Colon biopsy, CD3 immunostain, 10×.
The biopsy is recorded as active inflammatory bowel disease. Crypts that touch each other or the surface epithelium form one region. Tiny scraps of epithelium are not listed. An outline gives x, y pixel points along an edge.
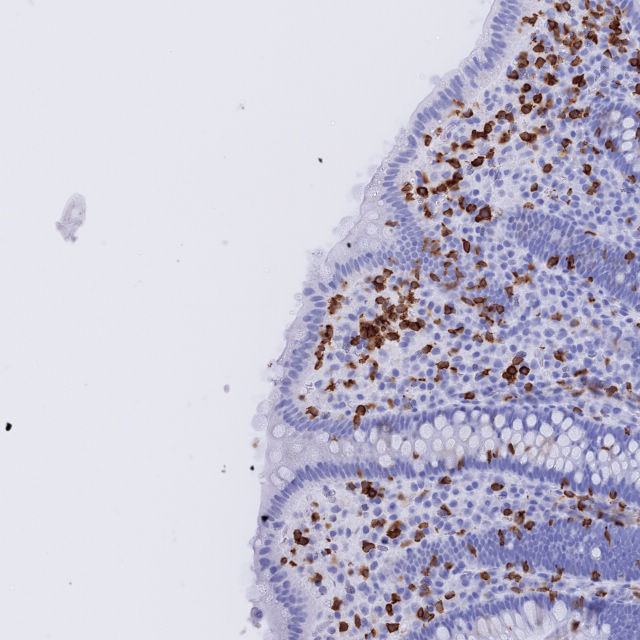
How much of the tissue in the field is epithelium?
About 45%.
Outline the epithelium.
536,0 493,0 474,50 448,75 435,79 363,189 358,213 340,222 347,228 327,252 313,254 297,295 298,311 272,365 272,389 257,407 267,450 250,543 251,570 258,589 254,605 267,621 270,639 312,638 316,601 284,553 283,540 294,508 315,489 478,472 639,508 639,429 598,422 561,405 453,404 347,417 323,413 308,400 308,378 334,299 371,275 425,281 485,325 503,324 520,314 524,298 514,286 478,273 438,239 417,211 413,167 435,133 501,70 533,22
609,99 588,110 588,128 614,169 639,188 639,107
607,0 608,4 630,24 639,38 639,0
498,214 505,236 541,265 578,277 639,315 639,251 530,204
626,339 623,348 629,360 630,375 639,387 639,335
639,526 605,525 577,516 552,517 523,526 495,525 423,541 388,558 375,577 381,583 402,584 449,578 467,570 520,570 592,582 639,583
639,605 557,591 507,594 417,623 398,639 639,639